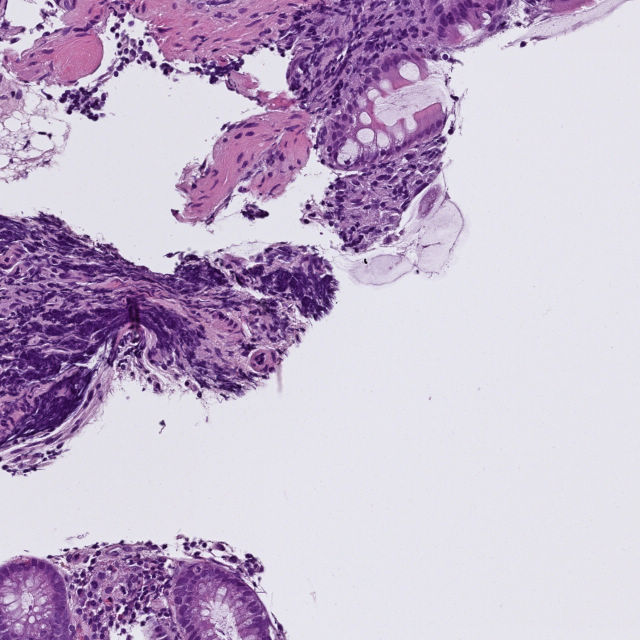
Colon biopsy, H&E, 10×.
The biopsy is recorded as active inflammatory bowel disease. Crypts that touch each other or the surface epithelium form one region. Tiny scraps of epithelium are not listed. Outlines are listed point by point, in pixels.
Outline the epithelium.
425,53 409,51 387,56 358,83 344,108 324,125 316,139 316,149 324,163 342,171 355,171 400,155 443,130 450,114 440,102 390,124 378,115 379,101 428,76
430,40 446,49 486,38 496,32 502,12 512,0 423,0 428,12
527,0 540,13 550,16 571,13 601,0
0,568 0,639 78,639 67,588 56,567 38,558 26,558
182,566 172,595 184,639 273,639 265,606 239,575 206,561
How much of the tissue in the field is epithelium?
About 15%.